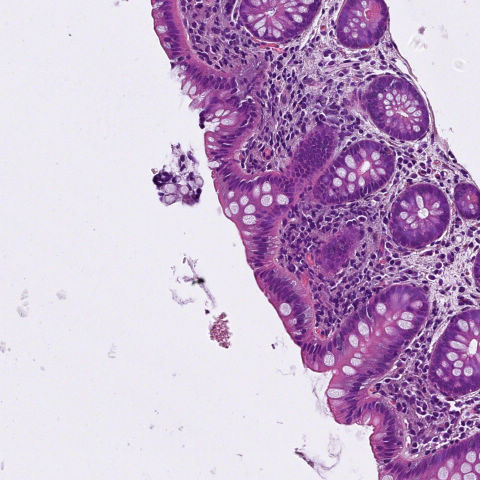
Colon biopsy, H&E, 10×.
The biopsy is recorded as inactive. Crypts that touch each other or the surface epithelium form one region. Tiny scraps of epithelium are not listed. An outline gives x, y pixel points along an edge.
Epithelium makes up about 50% of the tissue, in 8 regions, 5 cut by the border.
Epithelium:
(150, 0) (153, 30) (205, 129) (204, 151) (220, 204) (239, 231) (257, 285) (299, 348) (305, 366) (331, 374) (325, 395) (335, 420) (346, 426) (372, 428) (369, 443) (378, 479) (479, 479) (479, 433) (426, 457) (408, 458) (400, 419) (385, 401) (371, 394) (371, 386) (390, 370) (425, 323) (431, 304) (427, 292) (413, 284) (391, 285) (352, 314) (332, 336) (321, 337) (314, 327) (306, 291) (277, 263) (279, 226) (298, 195) (308, 192) (315, 200) (334, 206) (370, 196) (386, 186) (394, 174) (396, 161) (389, 148) (374, 140) (362, 140) (335, 156) (336, 133) (322, 125) (308, 134) (283, 168) (258, 176) (247, 174) (240, 167) (238, 151) (262, 113) (258, 94) (265, 66) (247, 63) (234, 70) (218, 71) (203, 64) (188, 45) (178, 0)
(239, 19) (257, 39) (283, 45) (308, 30) (323, 0) (242, 0)
(384, 0) (348, 0) (336, 22) (336, 36) (342, 45) (353, 50) (363, 50) (384, 36) (390, 23) (389, 7)
(379, 77) (362, 98) (371, 120) (379, 130) (400, 141) (422, 139) (429, 130) (431, 117) (417, 87) (389, 73)
(354, 227) (333, 236) (316, 256) (317, 263) (325, 272) (335, 272) (342, 268) (355, 250) (360, 234)
(431, 184) (408, 188) (393, 205) (389, 229) (400, 245) (418, 249) (430, 244) (443, 234) (450, 222) (448, 200)
(461, 183) (453, 194) (453, 203) (457, 212) (468, 221) (476, 220) (479, 218) (479, 189) (474, 184)
(479, 309) (453, 317) (431, 357) (429, 380) (453, 397) (479, 389)